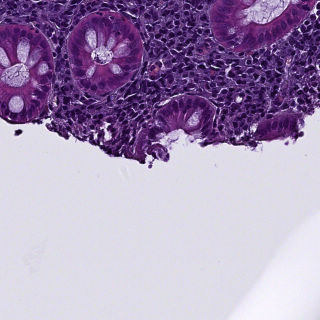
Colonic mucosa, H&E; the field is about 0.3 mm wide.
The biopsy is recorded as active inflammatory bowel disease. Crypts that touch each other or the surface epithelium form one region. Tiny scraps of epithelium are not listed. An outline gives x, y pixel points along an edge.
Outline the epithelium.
0,28 0,117 21,124 35,118 46,106 55,65 43,36 25,26
113,14 86,19 69,42 74,77 84,90 93,94 109,92 124,84 141,61 143,49 137,33 126,21
209,103 196,96 179,97 168,103 140,134 136,142 137,160 143,164 149,157 153,157 164,163 168,162 171,155 163,139 172,133 184,133 199,139 211,138 215,132 215,120
212,28 227,47 252,50 279,40 298,26 317,0 217,0 211,11
303,119 295,113 269,117 257,127 253,137 259,142 281,141 295,137 299,132
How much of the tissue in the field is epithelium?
About 35%.